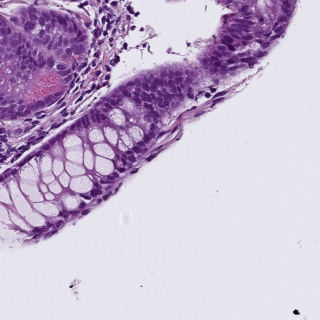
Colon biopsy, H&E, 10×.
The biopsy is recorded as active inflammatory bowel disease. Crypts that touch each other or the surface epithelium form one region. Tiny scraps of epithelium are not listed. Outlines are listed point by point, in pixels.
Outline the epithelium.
(77, 19) (34, 6) (21, 6) (8, 18) (0, 13) (1, 122) (47, 108) (72, 88) (89, 45)
(297, 0) (215, 0) (227, 11) (193, 60) (166, 63) (123, 82) (1, 174) (0, 188) (9, 192) (14, 185) (42, 219) (27, 221) (23, 232) (35, 239) (49, 236) (86, 213) (143, 160) (166, 122) (205, 84) (217, 85) (258, 64) (288, 28)
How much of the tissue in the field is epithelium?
About 65%.